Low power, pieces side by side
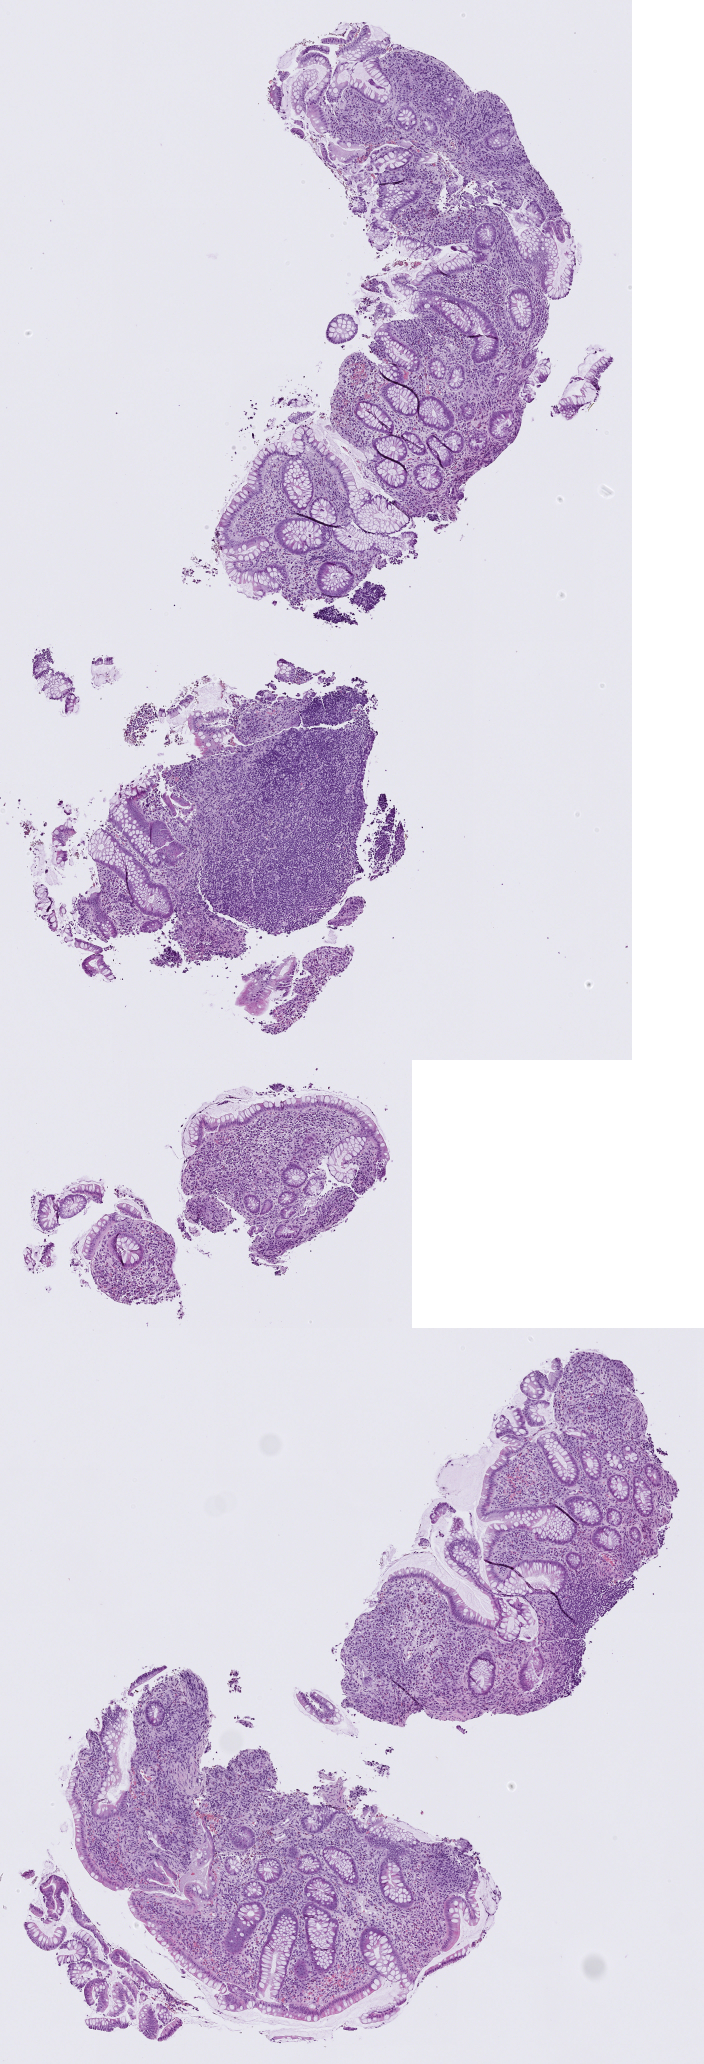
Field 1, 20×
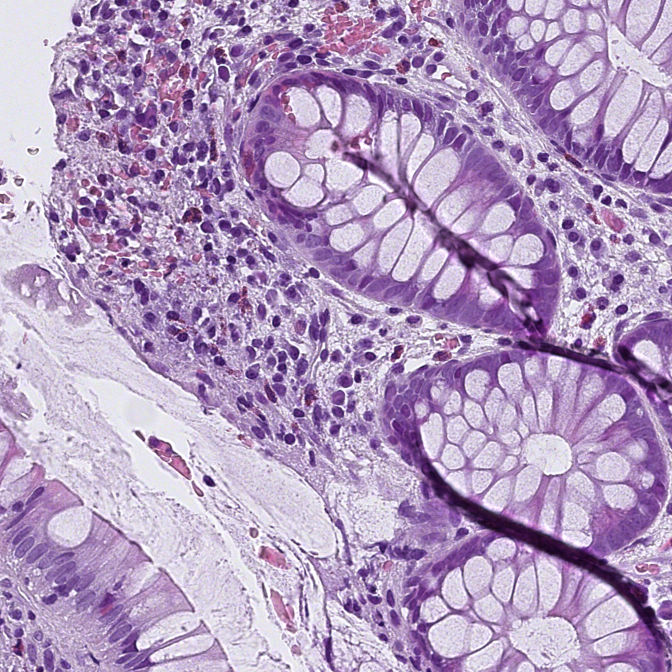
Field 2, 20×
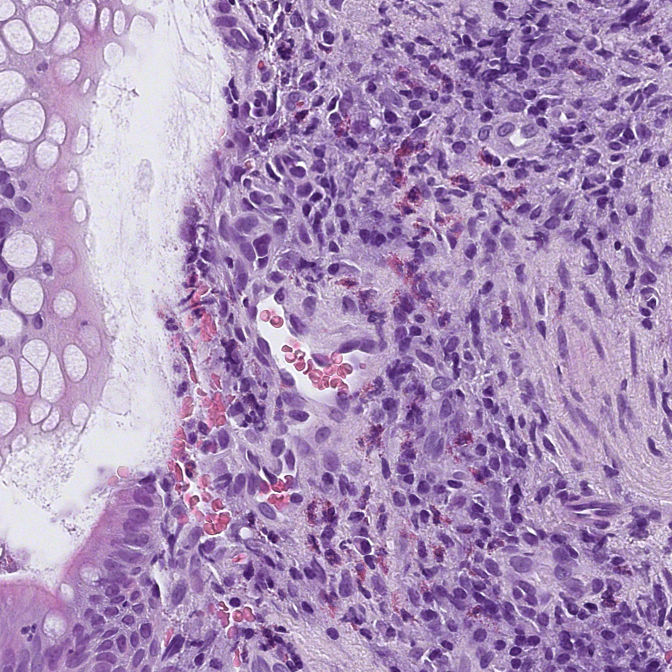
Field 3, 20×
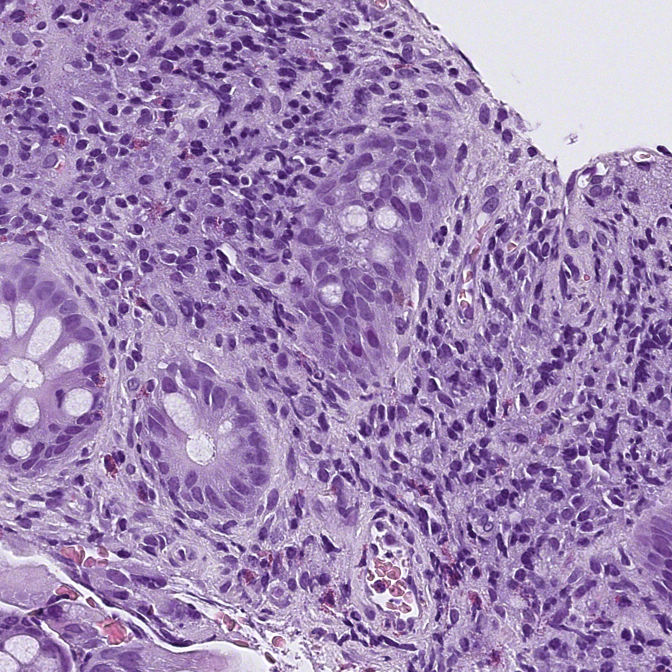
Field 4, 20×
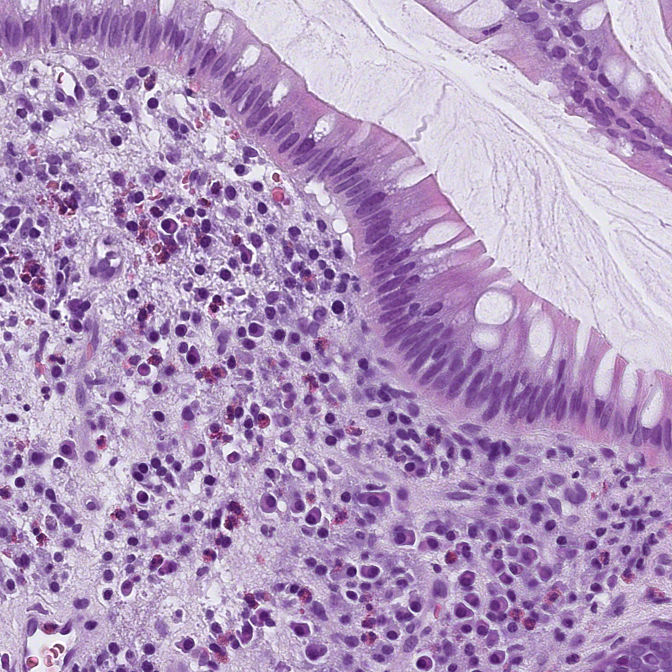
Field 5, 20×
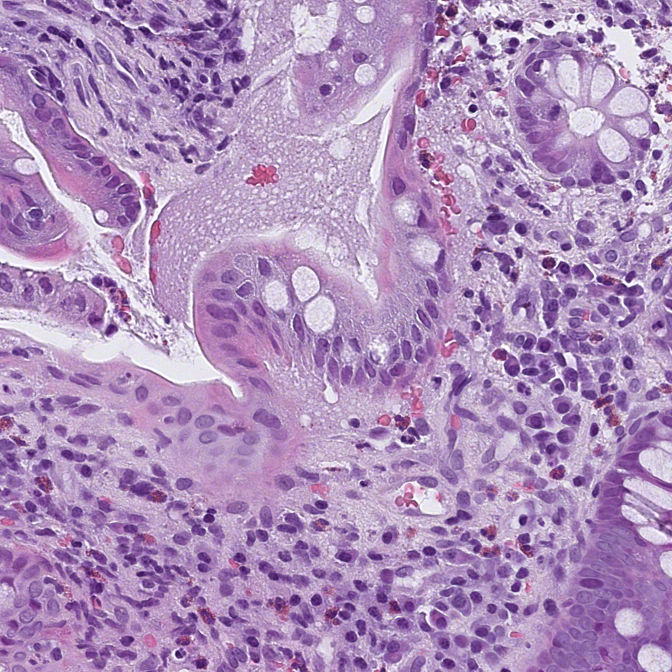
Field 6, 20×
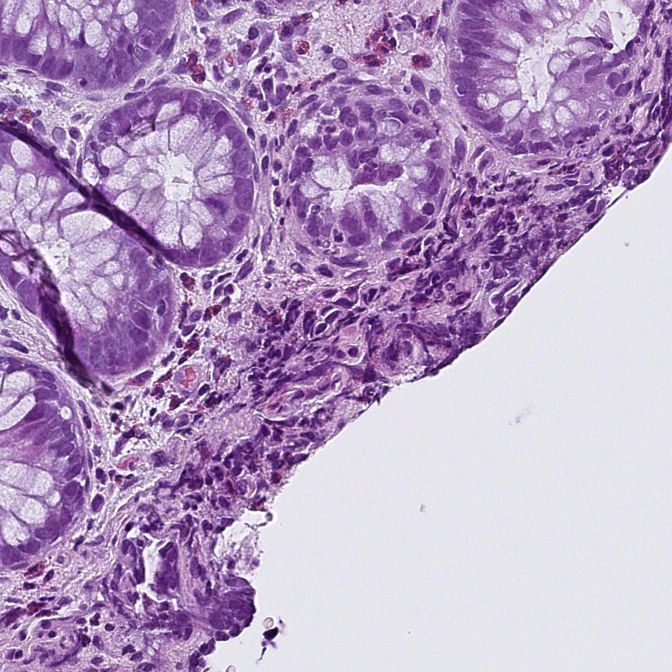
Colon biopsy, hematoxylin and eosin, low and high power.
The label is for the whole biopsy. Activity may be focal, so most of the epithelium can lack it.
Inflammatory bowel disease, active.